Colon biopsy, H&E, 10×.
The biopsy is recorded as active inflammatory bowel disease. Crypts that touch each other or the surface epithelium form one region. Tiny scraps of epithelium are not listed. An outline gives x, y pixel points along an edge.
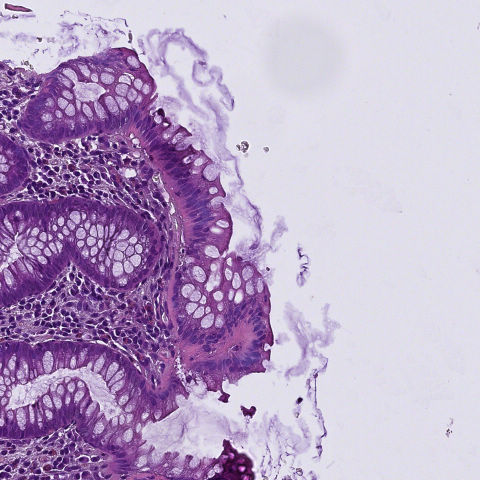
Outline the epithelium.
68,60 48,75 20,125 30,137 55,144 125,136 150,157 183,233 168,315 181,367 153,384 98,343 3,342 0,438 24,441 74,426 109,458 114,479 255,479 251,459 228,444 216,457 166,452 157,458 144,429 176,411 195,386 216,391 258,373 272,351 270,290 255,261 230,249 234,223 221,176 211,174 212,159 187,128 157,106 156,83 134,50
163,242 152,223 121,205 74,196 4,205 0,308 43,292 70,264 106,288 130,290 151,274
0,132 0,197 17,190 30,172 29,158 24,148
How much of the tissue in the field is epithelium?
About 55%.